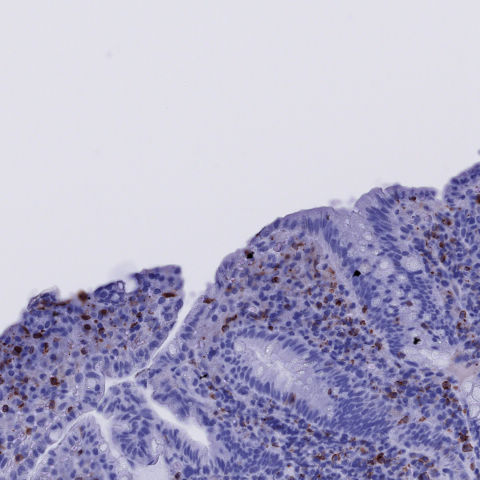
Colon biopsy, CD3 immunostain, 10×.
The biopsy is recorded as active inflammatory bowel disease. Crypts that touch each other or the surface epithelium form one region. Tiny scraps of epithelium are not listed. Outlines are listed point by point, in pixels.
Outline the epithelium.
242,247 221,258 192,305 192,290 181,286 163,306 151,337 85,363 79,399 84,417 46,453 31,479 73,479 81,457 107,479 143,479 143,470 159,466 171,479 284,475 278,454 236,436 179,387 179,367 207,341 208,322
275,221 274,228 328,248 390,354 451,386 479,449 479,366 449,338 430,263 400,238 397,226 400,207 413,200 440,198 455,205 479,176 479,160 440,188 380,186 351,208 316,207
221,344 216,358 221,373 233,374 308,421 430,451 449,479 467,478 458,450 446,436 365,390 297,338 272,327 248,326 236,327
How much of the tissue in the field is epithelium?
About 45%.